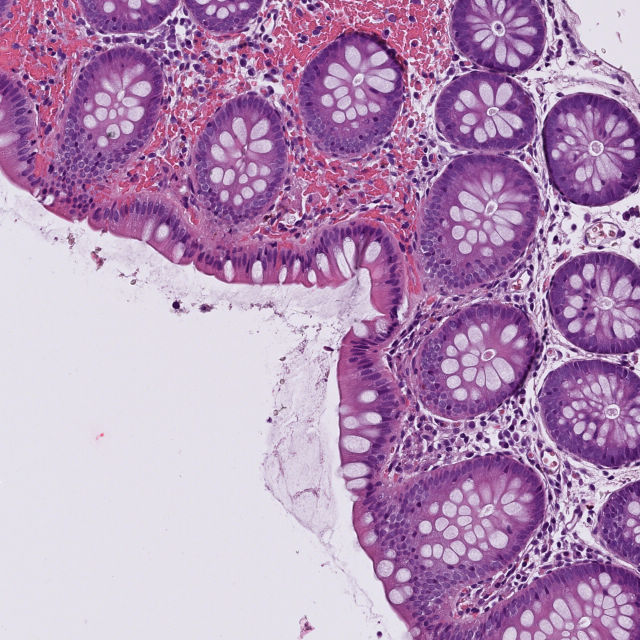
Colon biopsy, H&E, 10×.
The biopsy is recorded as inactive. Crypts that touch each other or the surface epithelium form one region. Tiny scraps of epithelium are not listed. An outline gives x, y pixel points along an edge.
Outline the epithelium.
(0, 69) (0, 169) (55, 215) (144, 242) (230, 285) (335, 288) (367, 272) (375, 314) (352, 327) (339, 350) (340, 468) (357, 541) (412, 639) (639, 639) (639, 577) (599, 561) (552, 571) (480, 616) (455, 615) (458, 594) (510, 565) (543, 521) (546, 491) (530, 467) (497, 453) (405, 482) (384, 479) (405, 408) (384, 350) (401, 327) (409, 276) (429, 292) (477, 289) (522, 255) (543, 211) (533, 175) (489, 153) (518, 148) (535, 132) (535, 105) (509, 77) (543, 53) (548, 29) (535, 0) (459, 0) (452, 11) (453, 40) (486, 70) (442, 92) (436, 122) (449, 141) (480, 153) (458, 158) (433, 185) (416, 220) (411, 266) (392, 234) (368, 219) (327, 226) (305, 242) (263, 240) (256, 225) (283, 185) (289, 150) (281, 115) (254, 93) (206, 118) (192, 143) (196, 196) (119, 189) (161, 114) (164, 74) (147, 52) (117, 47) (85, 67) (40, 152) (25, 87)
(77, 4) (96, 29) (110, 34) (137, 34) (158, 26) (180, 0) (77, 0)
(204, 29) (228, 37) (238, 34) (256, 16) (264, 0) (184, 0)
(374, 31) (351, 29) (328, 42) (297, 83) (297, 105) (307, 132) (330, 155) (366, 153) (397, 121) (407, 71) (393, 46)
(581, 92) (550, 111) (542, 152) (552, 185) (567, 200) (603, 207) (624, 199) (639, 180) (639, 122) (616, 100)
(563, 265) (548, 296) (549, 311) (563, 336) (594, 354) (638, 350) (639, 266) (615, 252) (591, 252)
(514, 307) (474, 304) (424, 341) (414, 374) (428, 410) (467, 419) (493, 411) (525, 385) (541, 344) (532, 320)
(548, 375) (539, 397) (541, 417) (558, 446) (611, 469) (639, 460) (639, 377) (600, 359) (578, 359)
(639, 481) (616, 491) (599, 512) (596, 525) (601, 543) (606, 549) (639, 565)
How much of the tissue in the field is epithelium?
About 60%.